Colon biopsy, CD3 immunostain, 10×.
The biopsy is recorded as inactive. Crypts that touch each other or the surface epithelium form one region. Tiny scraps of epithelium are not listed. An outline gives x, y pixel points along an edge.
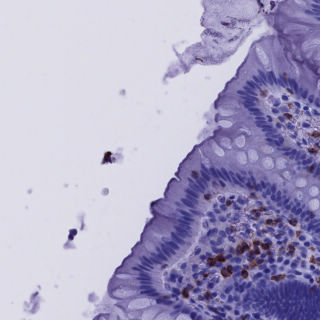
Epithelium:
319,0 285,0 273,32 253,43 215,101 213,131 153,205 93,319 208,319 168,296 161,276 187,254 220,194 252,192 319,240 319,161 291,143 267,110 268,97 282,92 319,109
244,298 246,308 266,317 319,319 319,285 300,280 261,282
Epithelium makes up about 55% of the tissue, in 2 regions, 2 cut by the border.